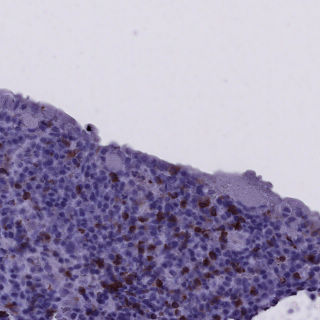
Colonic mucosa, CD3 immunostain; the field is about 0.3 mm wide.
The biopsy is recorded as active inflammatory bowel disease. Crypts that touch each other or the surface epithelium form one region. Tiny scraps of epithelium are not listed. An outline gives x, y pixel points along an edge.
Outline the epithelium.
0,88 0,114 19,114 54,126 62,126 87,140 99,136 99,130 92,123 82,125 61,108 32,100 7,88
121,147 124,154 131,159 151,167 163,169 176,176 197,178 202,174 200,169 192,165 160,160 156,155 135,149 127,144 124,144
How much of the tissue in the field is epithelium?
About 5%.